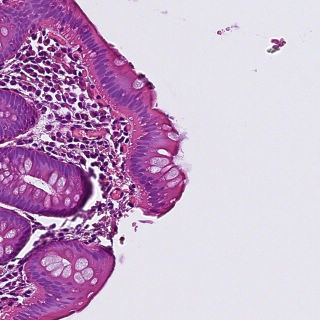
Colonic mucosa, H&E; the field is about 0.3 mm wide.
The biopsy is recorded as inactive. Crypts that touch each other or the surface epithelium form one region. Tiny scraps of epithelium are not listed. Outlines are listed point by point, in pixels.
Epithelium makes up about 55% of the tissue, in 4 regions, 4 cut by the border.
Epithelium:
10,89 0,89 0,143 26,132 38,122 40,116 32,103
0,5 0,67 39,29 61,36 80,55 104,98 131,124 126,163 138,189 139,206 152,217 168,213 181,198 187,176 177,163 180,135 158,107 152,84 101,35 74,0 12,0
113,251 77,239 40,242 25,258 34,293 0,319 61,319 81,311 112,275
84,170 28,147 0,148 0,201 8,206 0,207 0,265 18,256 32,232 28,221 11,208 44,217 75,216 94,192